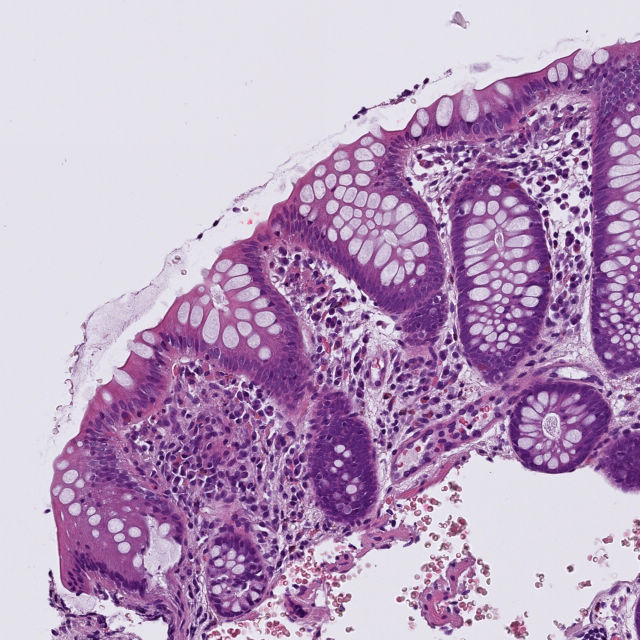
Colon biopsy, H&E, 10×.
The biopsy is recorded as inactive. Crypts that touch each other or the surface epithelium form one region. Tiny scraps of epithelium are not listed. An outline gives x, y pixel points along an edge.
Epithelium makes up about 50% of the tissue, in 6 regions, 2 cut by the border.
Epithelium:
(639, 40) (600, 48) (584, 64) (578, 50) (536, 72) (444, 95) (400, 129) (381, 127) (340, 144) (249, 237) (226, 248) (200, 284) (178, 297) (156, 326) (137, 335) (120, 369) (126, 380) (115, 377) (97, 390) (80, 430) (53, 463) (50, 497) (64, 587) (79, 595) (120, 591) (150, 605) (155, 620) (173, 619) (169, 599) (153, 583) (147, 554) (160, 540) (184, 557) (186, 524) (170, 501) (136, 480) (122, 455) (122, 433) (163, 404) (176, 362) (201, 360) (243, 376) (289, 415) (305, 412) (311, 368) (302, 329) (269, 275) (269, 256) (278, 245) (306, 249) (353, 281) (383, 312) (406, 314) (402, 328) (410, 346) (437, 339) (448, 315) (445, 257) (434, 217) (407, 176) (409, 157) (420, 146) (481, 141) (560, 96) (587, 104) (592, 344) (607, 372) (622, 376) (639, 369)
(482, 171) (455, 195) (450, 241) (464, 354) (486, 382) (500, 384) (539, 338) (553, 274) (537, 204) (513, 179)
(533, 380) (520, 394) (511, 416) (512, 449) (532, 471) (548, 475) (572, 472) (588, 459) (608, 429) (612, 410) (589, 385) (549, 378)
(326, 391) (312, 412) (308, 476) (316, 504) (326, 517) (353, 526) (370, 514) (378, 500) (377, 454) (370, 430) (351, 401) (339, 391)
(628, 433) (609, 446) (599, 462) (610, 482) (624, 491) (637, 492) (639, 491) (639, 433)
(229, 532) (207, 545) (204, 582) (207, 600) (217, 615) (241, 620) (267, 598) (269, 581) (252, 540) (240, 532)